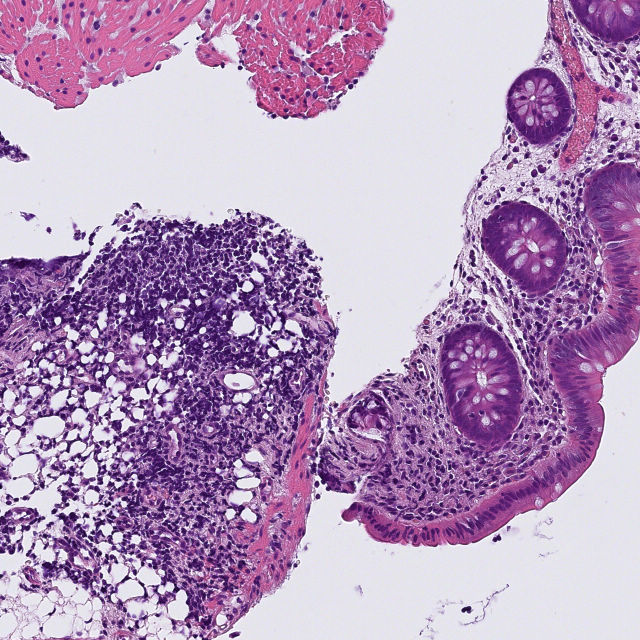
Colonic mucosa, H&E; the field is about 0.6 mm wide.
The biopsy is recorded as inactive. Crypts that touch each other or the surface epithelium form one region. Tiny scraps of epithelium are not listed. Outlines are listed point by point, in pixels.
Epithelium makes up about 15% of the tissue, in 6 regions, 2 cut by the border.
Epithelium:
534,68 524,72 512,84 506,97 508,118 522,136 534,144 545,145 566,130 573,110 569,93 559,77 549,69
569,0 580,23 608,43 627,40 639,32 639,0
638,168 615,163 595,172 586,184 585,207 599,235 609,298 596,321 559,336 549,347 547,360 566,407 566,442 523,481 507,486 453,519 410,524 370,504 355,502 344,511 345,520 356,519 372,538 383,543 414,547 467,545 499,530 517,515 554,502 591,466 605,426 603,378 639,335
510,202 495,210 483,224 482,245 493,262 519,287 532,293 544,292 556,284 564,270 568,254 565,237 546,212 527,202
465,324 446,337 440,350 445,403 462,433 493,446 516,427 525,388 516,356 505,340 483,323
376,393 371,393 361,401 346,419 351,434 364,441 371,433 379,434 385,439 393,432 395,424 388,407